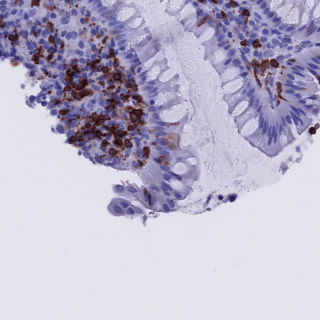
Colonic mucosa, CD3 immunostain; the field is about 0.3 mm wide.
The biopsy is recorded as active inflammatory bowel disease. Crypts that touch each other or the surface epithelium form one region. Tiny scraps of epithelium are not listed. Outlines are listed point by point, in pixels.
Epithelium:
86,0 138,79 150,114 149,165 140,185 122,180 112,186 116,196 106,208 113,216 139,217 145,226 149,218 176,210 200,180 201,160 187,142 197,93 193,85 184,87 190,79 187,66 178,71 170,56 188,39 197,42 217,76 238,132 261,153 279,155 319,115 319,44 291,61 272,109 224,27 196,0
247,0 281,31 319,38 319,0
Epithelium makes up about 45% of the tissue, in 2 regions, 2 cut by the border.